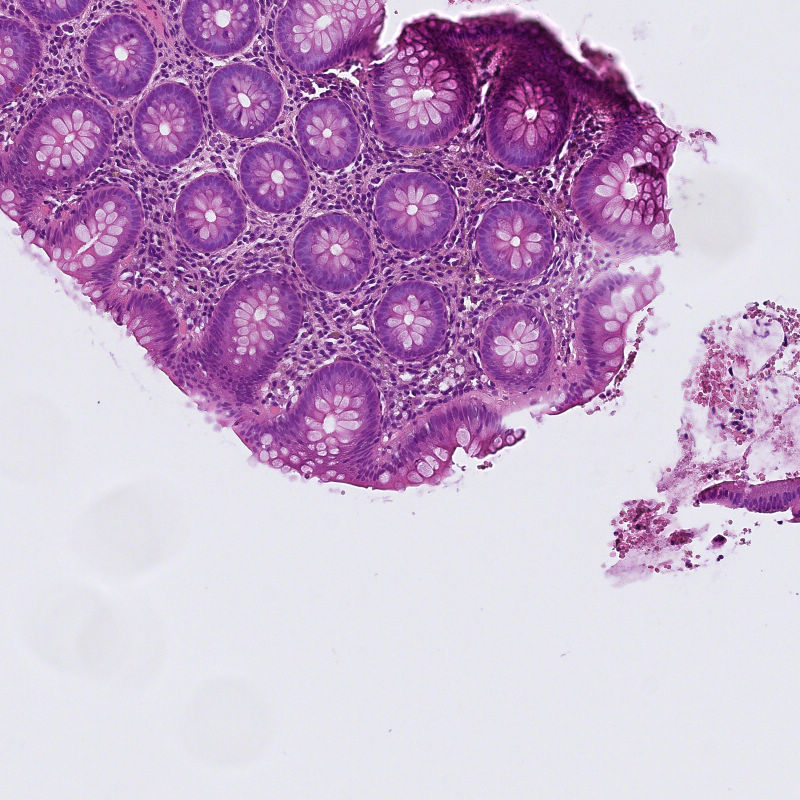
Colonic mucosa, H&E; the field is about 0.7 mm wide.
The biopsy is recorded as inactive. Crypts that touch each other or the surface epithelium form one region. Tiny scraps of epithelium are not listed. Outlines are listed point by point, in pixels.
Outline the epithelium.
0,147 0,208 24,243 41,249 98,310 124,326 154,365 258,461 327,483 382,491 433,485 449,471 457,448 484,456 521,439 523,429 502,421 508,412 545,404 559,414 590,402 622,368 627,328 655,294 653,274 599,279 582,298 576,360 561,375 544,317 527,305 506,305 488,321 479,350 509,400 502,407 476,398 455,401 385,441 374,380 350,361 319,369 292,407 263,408 264,386 304,319 303,302 284,276 266,271 239,280 206,329 187,338 164,298 122,284 122,265 144,224 135,195 112,186 61,219 47,217 47,198 80,183 108,154 113,124 98,102 53,98 11,146
8,18 0,18 0,108 22,91 43,54 40,36 29,26
18,1 31,17 43,23 54,25 80,15 87,8 91,0
115,14 101,22 87,40 84,65 96,88 125,100 148,84 158,60 155,45 142,24 124,14
176,82 155,88 134,117 138,149 147,161 160,167 186,159 203,135 202,108 192,91
184,5 182,25 187,37 202,51 220,58 243,50 254,38 260,22 255,0 188,0
238,63 227,65 214,75 208,97 218,127 243,140 254,138 272,127 281,112 285,96 272,74 253,65
275,34 286,58 308,74 363,61 377,130 409,149 441,144 465,125 475,96 474,58 487,48 502,49 509,63 487,108 493,155 518,170 538,168 564,143 575,108 598,108 605,140 575,182 577,215 598,243 626,259 678,245 666,207 666,174 680,134 619,83 613,68 597,77 537,21 507,12 457,22 428,16 381,48 387,16 382,0 288,0
312,100 298,114 296,137 315,164 327,171 336,171 354,160 360,147 361,133 355,116 345,103 334,97
219,173 195,179 176,204 175,226 190,246 203,253 230,246 245,228 247,220 242,198 234,185
265,142 246,153 239,177 258,208 284,214 305,200 310,191 310,178 303,161 293,151 276,142
327,213 300,232 294,257 317,287 339,293 366,278 374,253 371,239 357,221 346,214
404,172 394,175 379,188 375,219 391,242 402,249 421,252 440,242 450,231 457,207 452,193 436,177 421,172
505,201 494,206 476,231 476,250 493,276 519,283 536,278 546,268 555,247 555,233 548,216 536,205
417,279 394,285 374,314 376,334 384,349 408,362 430,356 440,346 449,323 440,291
799,477 762,484 725,481 702,491 699,499 706,504 743,508 761,514 789,510 799,519
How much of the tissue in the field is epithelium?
About 55%.